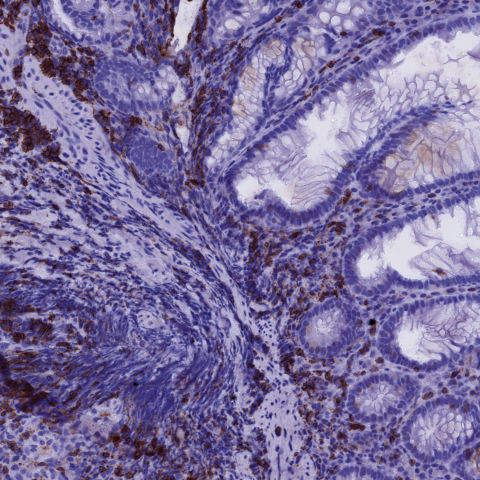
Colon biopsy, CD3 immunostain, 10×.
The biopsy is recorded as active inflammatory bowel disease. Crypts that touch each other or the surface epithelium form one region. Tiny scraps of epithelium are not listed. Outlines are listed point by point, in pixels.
Epithelium:
41,0 45,19 64,38 83,47 112,47 132,34 135,0
93,78 95,90 109,108 134,116 168,113 193,88 184,66 168,57 145,66 113,55 96,65
239,51 227,78 223,116 201,153 209,175 226,171 224,188 241,218 309,225 335,208 354,176 366,197 396,204 477,180 468,190 369,227 351,243 342,267 348,286 367,299 395,289 479,286 479,248 458,249 437,233 444,216 460,215 464,234 479,239 476,89 445,79 441,69 392,80 429,38 439,50 459,34 472,34 479,40 465,54 479,64 479,13 433,22 389,42 295,109 341,43 426,0 315,0 285,29 257,35; excluding 405,229 409,230 409,236 413,244 423,249 407,262 408,267 413,272 418,273 418,276 414,279 403,276 390,264 386,264 384,260 385,247 387,245 392,246; excluding 344,110 346,117 334,136 337,149 324,155 327,160 325,164 315,164 309,156 309,148 316,138 309,131 307,122 312,116 324,121 328,112 336,114 339,110
203,38 213,50 224,50 268,25 293,0 210,0
120,140 124,155 145,174 165,173 172,167 170,156 156,141 144,135 128,134
357,309 339,299 316,305 300,318 300,344 310,355 335,356 361,335 363,321
417,382 397,373 374,374 351,388 347,407 357,421 383,424 410,406 419,393
479,292 403,304 378,332 379,352 389,363 416,373 433,374 460,364 479,371
330,479 394,479 388,473 366,465 350,465 336,469
418,405 402,425 405,449 423,465 451,463 461,479 479,479 479,396 469,399 447,394
Epithelium makes up about 35% of the tissue, in 10 regions, 6 cut by the border.